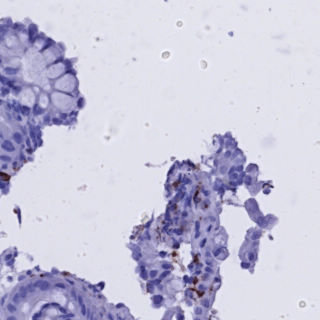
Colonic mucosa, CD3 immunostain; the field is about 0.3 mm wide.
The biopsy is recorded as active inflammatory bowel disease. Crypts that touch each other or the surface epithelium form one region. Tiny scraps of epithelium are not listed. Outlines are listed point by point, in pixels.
Epithelium makes up about 40% of the tissue, in 4 regions, 3 cut by the border.
Epithelium:
(1, 23) (2, 91) (41, 127) (74, 125) (85, 98) (75, 63) (65, 47) (33, 22)
(223, 228) (217, 228) (213, 232) (213, 241) (207, 250) (198, 291) (194, 297) (195, 307) (192, 319) (210, 319) (211, 306) (215, 303) (221, 288) (221, 264) (229, 257) (228, 233)
(253, 162) (246, 165) (242, 176) (243, 184) (250, 195) (250, 198) (244, 202) (243, 206) (247, 216) (254, 224) (246, 232) (245, 238) (238, 249) (240, 266) (243, 270) (253, 271) (259, 260) (261, 239) (272, 230) (276, 223) (275, 218) (272, 215) (266, 215) (254, 199) (260, 192) (263, 181) (260, 178) (260, 171) (257, 165)
(2, 311) (3, 319) (100, 319) (85, 292) (60, 277) (35, 277) (19, 283) (9, 292)